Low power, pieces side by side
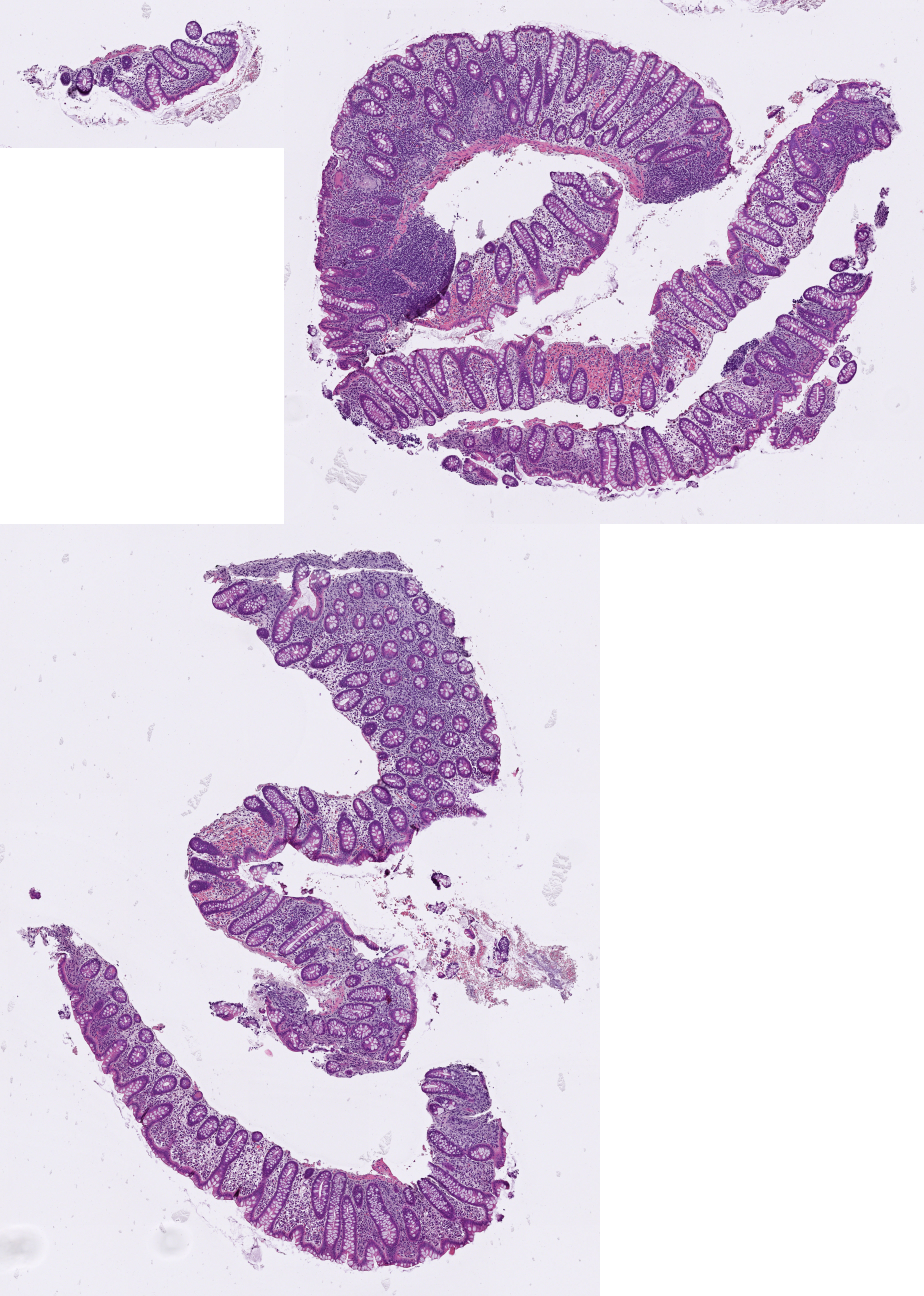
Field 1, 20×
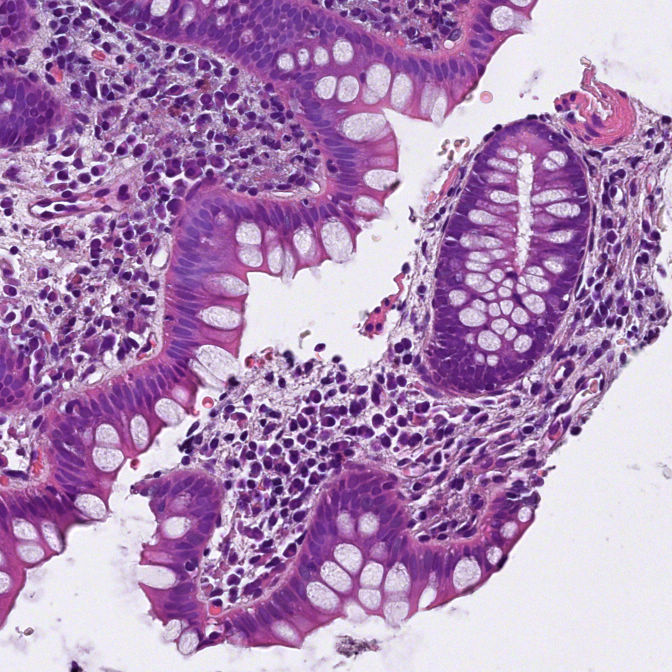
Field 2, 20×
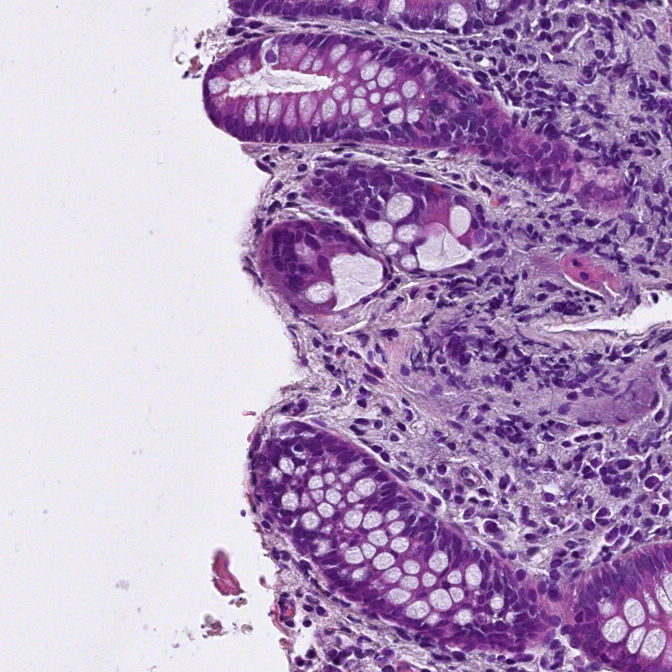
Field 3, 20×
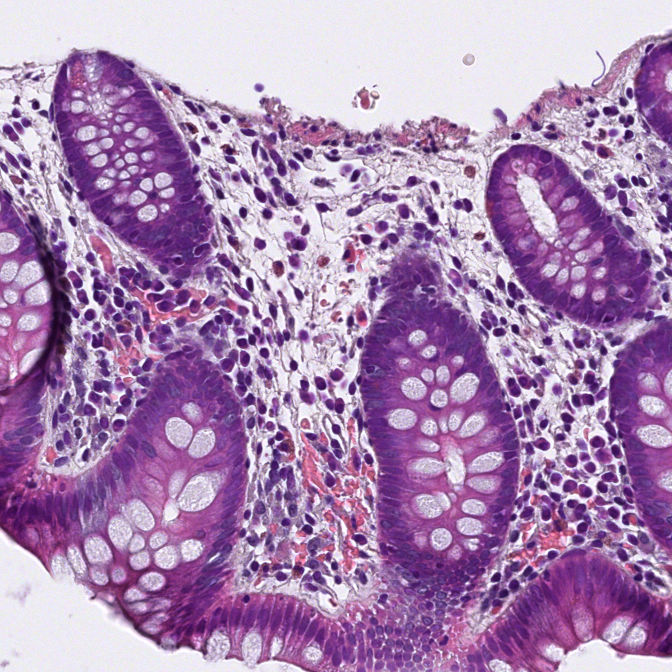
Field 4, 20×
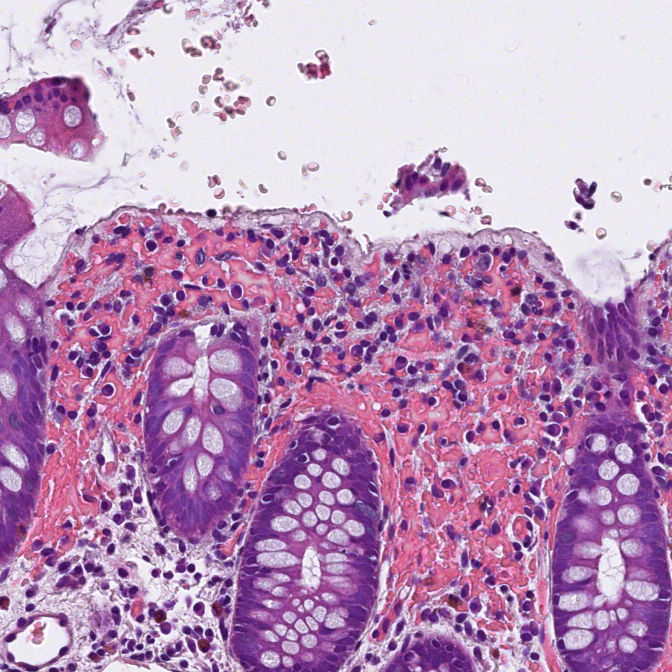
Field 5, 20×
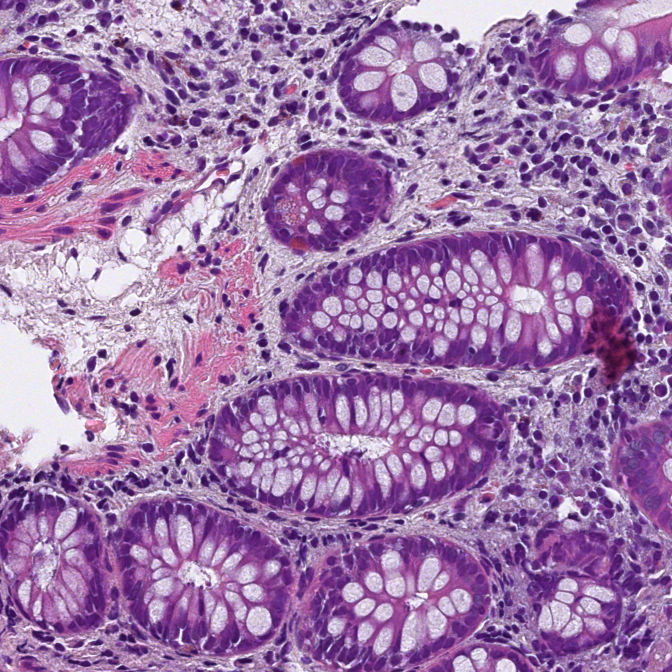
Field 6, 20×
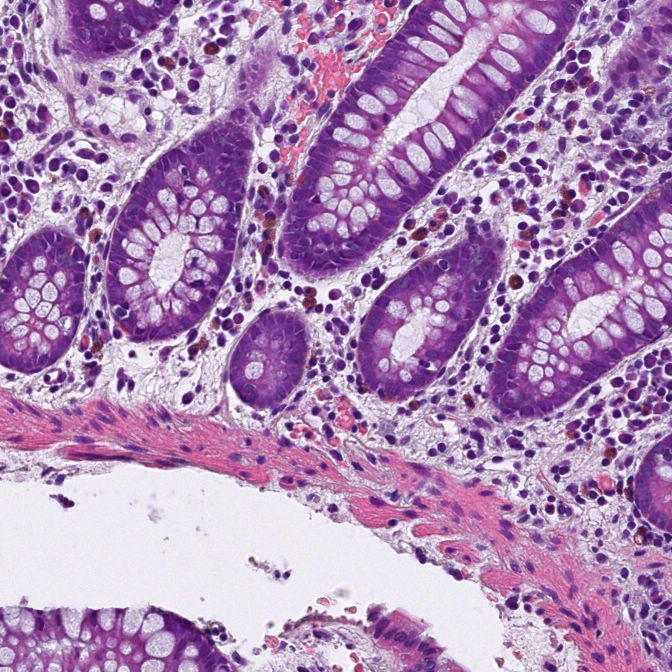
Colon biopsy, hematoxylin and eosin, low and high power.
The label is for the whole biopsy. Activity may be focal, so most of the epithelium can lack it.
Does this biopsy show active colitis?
Inactive: the epithelium is free of neutrophils.